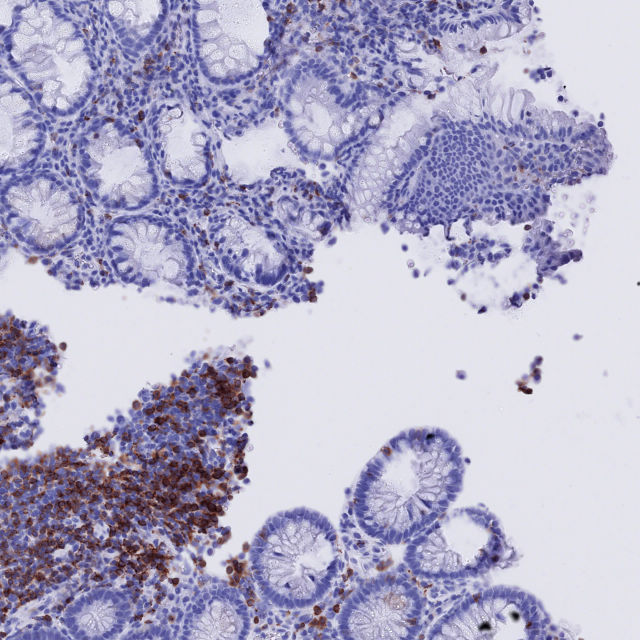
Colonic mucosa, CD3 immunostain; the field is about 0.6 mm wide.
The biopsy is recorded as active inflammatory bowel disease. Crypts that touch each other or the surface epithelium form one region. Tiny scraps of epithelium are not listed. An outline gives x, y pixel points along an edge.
Epithelium:
6,0 9,23 0,23 0,38 20,81 0,71 0,110 11,128 11,139 0,139 0,147 9,152 0,158 0,175 8,177 0,188 0,207 16,238 44,254 78,238 85,211 64,181 35,169 46,144 41,117 67,117 81,109 96,88 99,61 79,23 57,0; excluding 57,56 69,64 72,64 75,60 81,60 86,67 82,73 82,80 78,89 68,95 62,92 65,84 60,79 61,74 55,62
178,97 161,100 146,113 149,143 110,116 95,118 76,141 78,169 95,199 109,210 130,212 107,226 106,244 117,277 141,289 164,282 186,290 194,280 195,255 184,230 138,212 158,195 161,173 177,187 195,189 205,185 213,171 213,138 202,128 190,136 194,152 188,160 170,158 169,134 185,116; excluding 136,149 139,152 140,164 131,177 120,183 105,187 105,182 100,173 102,169 100,159 108,151 127,148
169,0 156,0 158,12 142,22 137,0 101,0 100,7 126,62 135,62 160,33 169,15
190,0 188,26 194,57 207,80 216,85 233,85 252,77 264,67 272,48 269,39 258,51 246,42 232,38 223,29 221,11 226,4 224,0
533,1 498,0 494,11 443,23 429,36 395,35 388,50 404,77 391,87 350,82 319,56 300,60 281,90 290,146 310,162 338,161 352,152 343,172 313,198 284,194 266,201 261,217 244,210 214,216 208,231 225,270 239,280 275,284 296,259 285,234 312,249 334,231 350,230 358,218 423,237 440,226 451,238 440,251 448,255 443,267 457,273 446,278 452,287 511,252 500,242 503,250 493,253 494,239 472,235 478,220 524,225 521,249 538,263 538,283 559,266 579,263 582,250 562,245 566,231 557,240 551,236 554,221 545,217 550,195 536,183 513,182 513,158 504,146 510,140 582,145 582,165 601,173 610,164 605,132 540,106 526,89 494,86 491,72 457,76 464,63 485,56 490,43 521,32 533,18; excluding 447,96 444,100 437,103 428,114 420,114 413,125 393,142 390,141 389,130 396,114 401,111 411,110 418,97 422,96 430,101 435,101 442,94
306,508 269,518 249,549 261,593 280,608 304,608 319,600 341,563 335,529 327,518; excluding 329,546 331,558 321,569 317,569 301,562 299,564 299,573 295,573 295,564 300,556 305,554 316,554 325,545
399,433 359,476 352,509 362,529 388,545 406,542 405,560 422,578 462,580 496,567 503,559 506,539 500,521 486,508 467,506 456,512 488,536 472,560 464,563 443,534 443,526 451,517 450,508 463,487 465,469 456,441 441,429 413,428; excluding 409,451 414,455 410,464 416,478 417,487 413,493 404,497 383,476 392,463
10,639 67,639 56,630 43,628 27,630
124,593 114,589 93,590 66,610 64,623 76,639 112,639 131,613 131,604
174,639 168,629 158,625 133,632 122,639
249,610 236,590 228,586 206,590 186,613 179,639 247,639 251,627
422,597 413,585 392,573 367,579 347,599 338,619 344,639 414,639 423,615
542,605 536,597 516,587 489,588 450,610 432,628 428,639 494,639 499,625 508,620 523,624 524,636 519,639 537,639 544,623
Epithelium makes up about 50% of the tissue, in 13 regions, 10 cut by the border.